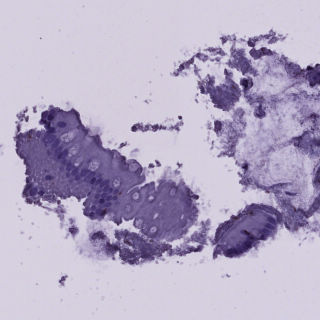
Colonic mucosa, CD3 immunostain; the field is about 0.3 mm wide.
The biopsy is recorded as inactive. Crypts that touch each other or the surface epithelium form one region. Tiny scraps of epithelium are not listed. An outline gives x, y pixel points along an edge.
Epithelium:
(16, 135) (13, 147) (26, 168) (23, 196) (29, 204) (73, 197) (91, 220) (132, 221) (143, 235) (169, 241) (185, 235) (196, 220) (196, 194) (172, 180) (149, 182) (137, 160) (106, 147) (75, 109) (51, 107) (41, 115) (39, 129)
(282, 214) (269, 206) (251, 204) (216, 230) (212, 240) (213, 255) (227, 258) (243, 256) (276, 233) (277, 225) (283, 221)
Epithelium makes up about 35% of the tissue, in 2 regions.